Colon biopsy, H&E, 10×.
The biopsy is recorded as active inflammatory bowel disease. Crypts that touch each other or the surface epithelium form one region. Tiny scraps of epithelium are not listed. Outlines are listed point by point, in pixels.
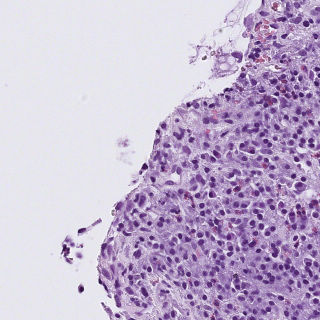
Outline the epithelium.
There is no epithelium in this field.